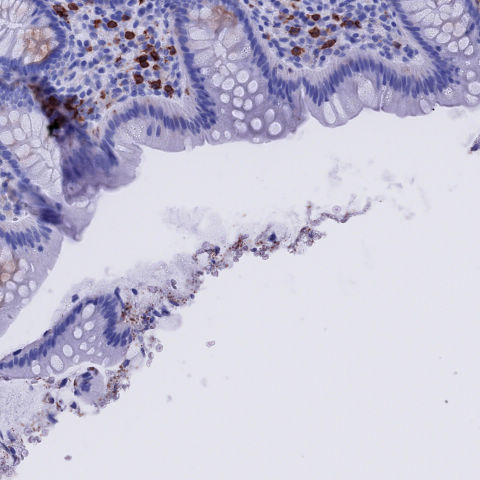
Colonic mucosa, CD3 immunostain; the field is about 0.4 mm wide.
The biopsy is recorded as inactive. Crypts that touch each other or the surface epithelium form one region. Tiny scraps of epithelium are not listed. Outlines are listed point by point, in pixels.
Epithelium:
479,4 387,0 421,49 420,64 360,53 321,72 282,73 237,0 163,0 187,97 182,105 145,99 119,107 98,140 0,77 0,156 28,200 25,220 0,225 0,337 48,276 63,242 92,219 102,193 134,178 144,147 179,153 277,140 310,117 337,128 366,110 415,117 479,105
0,0 0,65 21,75 37,74 55,66 68,40 54,11 42,0
136,327 112,292 88,293 41,340 1,357 0,377 36,380 87,364 69,388 78,400 93,404 106,391 100,369 126,361 138,338
Epithelium makes up about 55% of the tissue, in 3 regions, 3 cut by the border.